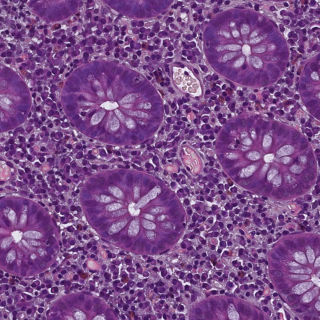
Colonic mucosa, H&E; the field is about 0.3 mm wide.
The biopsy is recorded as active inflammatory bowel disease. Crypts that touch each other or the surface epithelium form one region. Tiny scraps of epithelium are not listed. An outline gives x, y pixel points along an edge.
Epithelium makes up about 40% of the tissue, in 12 regions, 8 cut by the border.
Epithelium:
(0, 63) (0, 133) (16, 128) (27, 119) (32, 100) (25, 82) (14, 71)
(29, 0) (32, 10) (49, 22) (63, 20) (78, 10) (81, 0)
(68, 78) (61, 98) (68, 118) (81, 133) (108, 144) (132, 146) (157, 131) (164, 115) (162, 100) (153, 85) (130, 68) (98, 60)
(102, 0) (112, 9) (128, 17) (135, 19) (152, 18) (166, 11) (174, 0)
(215, 17) (203, 36) (210, 65) (227, 79) (253, 88) (276, 81) (290, 56) (276, 26) (251, 10) (230, 9)
(225, 125) (216, 152) (237, 184) (279, 201) (300, 196) (311, 188) (317, 162) (300, 132) (256, 114) (238, 116)
(319, 54) (302, 69) (298, 80) (298, 88) (306, 107) (319, 120)
(2, 198) (0, 267) (23, 277) (47, 269) (58, 252) (58, 237) (51, 217) (31, 200)
(91, 178) (81, 191) (80, 201) (89, 223) (104, 240) (136, 254) (153, 256) (169, 249) (180, 238) (186, 215) (174, 192) (163, 181) (141, 171) (124, 169)
(285, 237) (270, 252) (269, 276) (302, 319) (319, 319) (319, 235)
(47, 319) (118, 319) (107, 305) (86, 293) (62, 298) (52, 307)
(190, 319) (271, 319) (255, 306) (234, 297) (204, 300) (191, 310)